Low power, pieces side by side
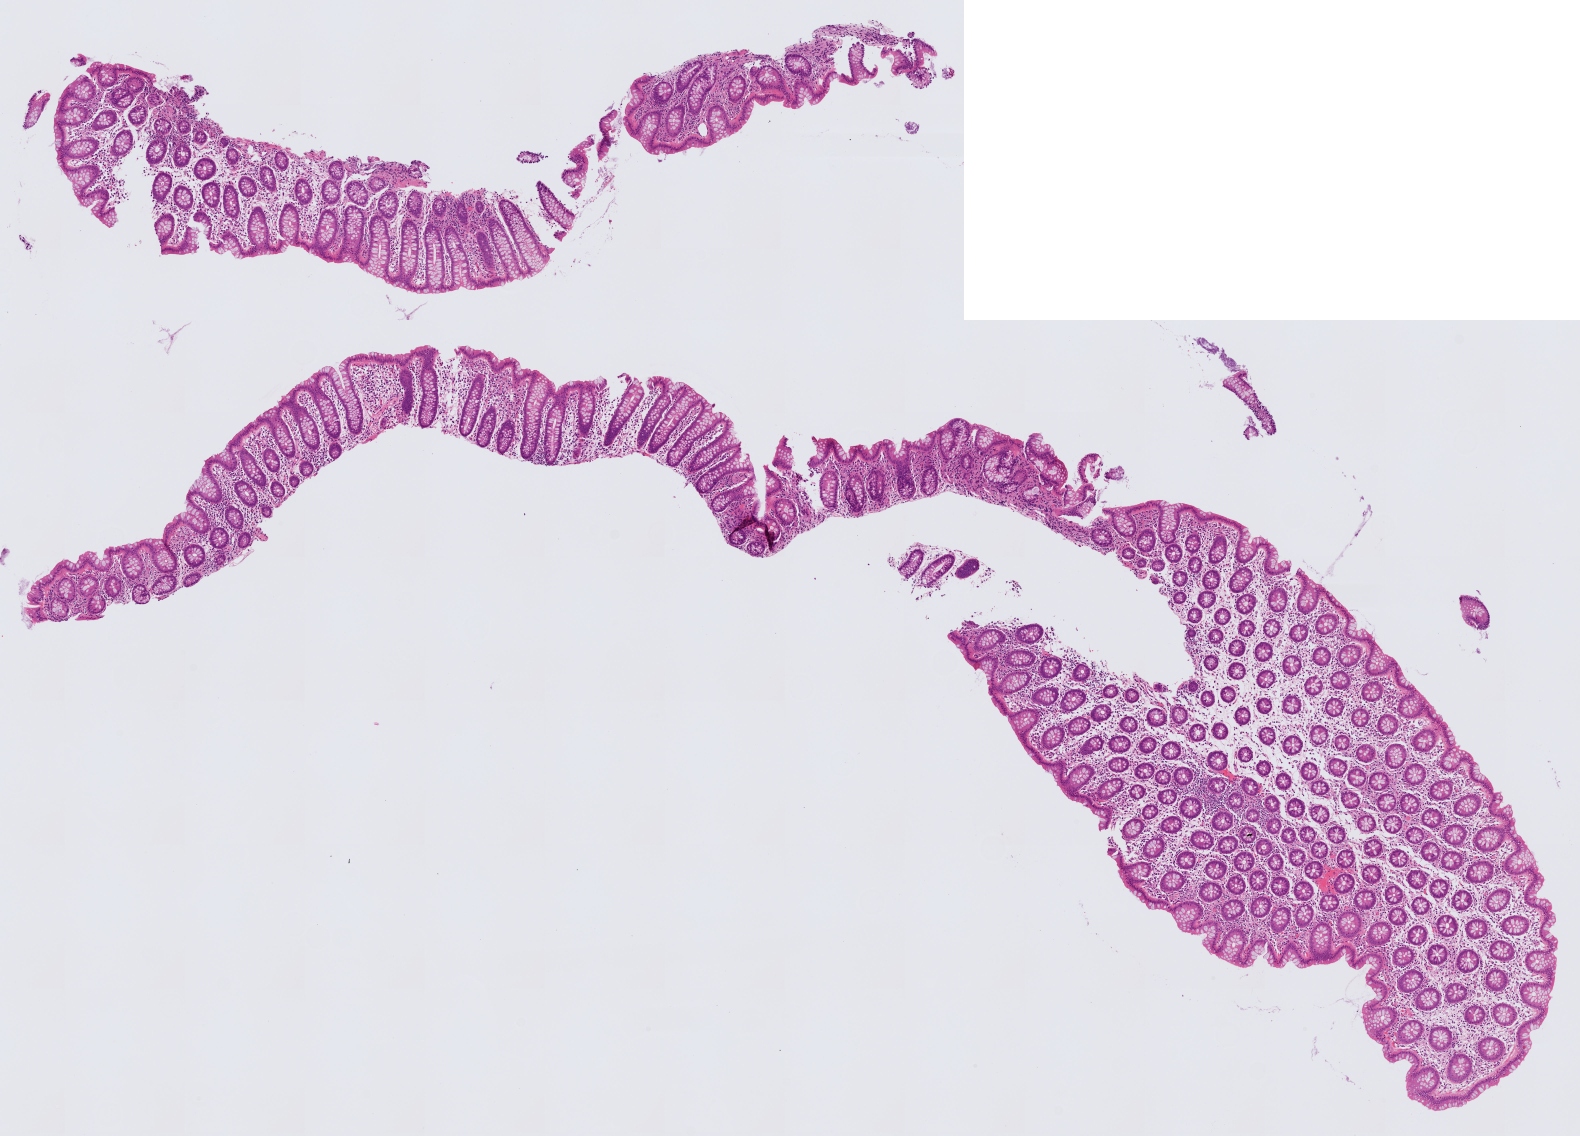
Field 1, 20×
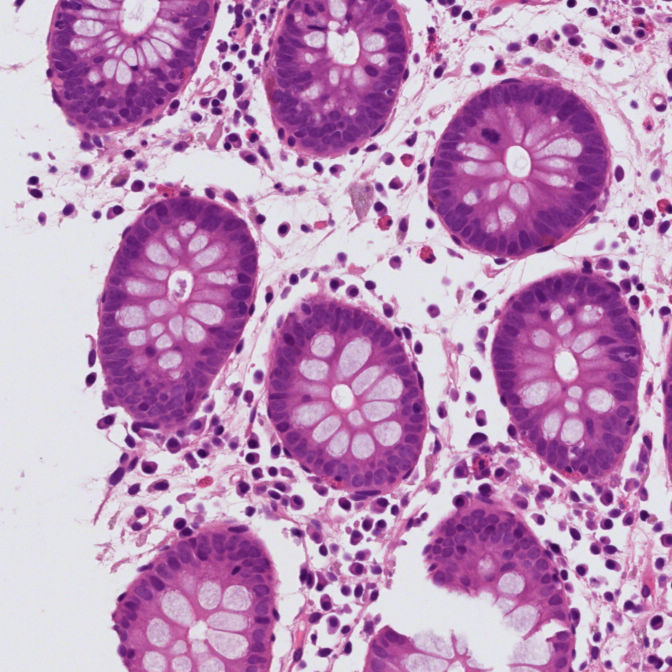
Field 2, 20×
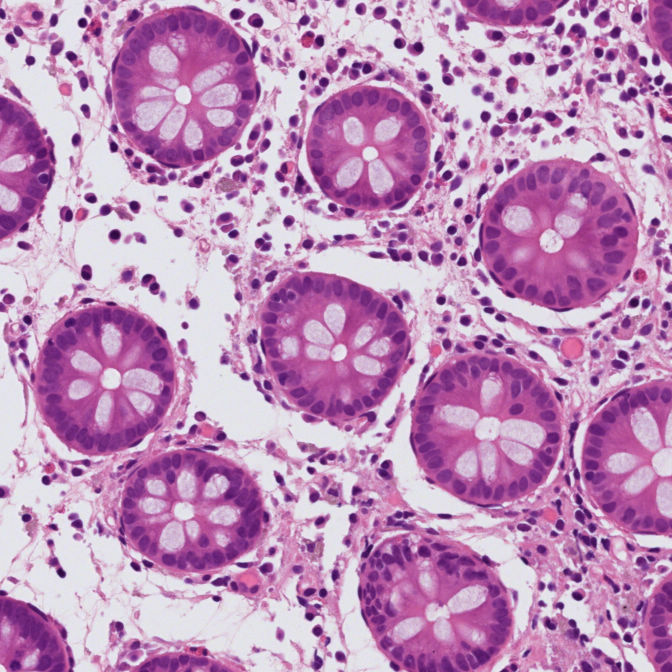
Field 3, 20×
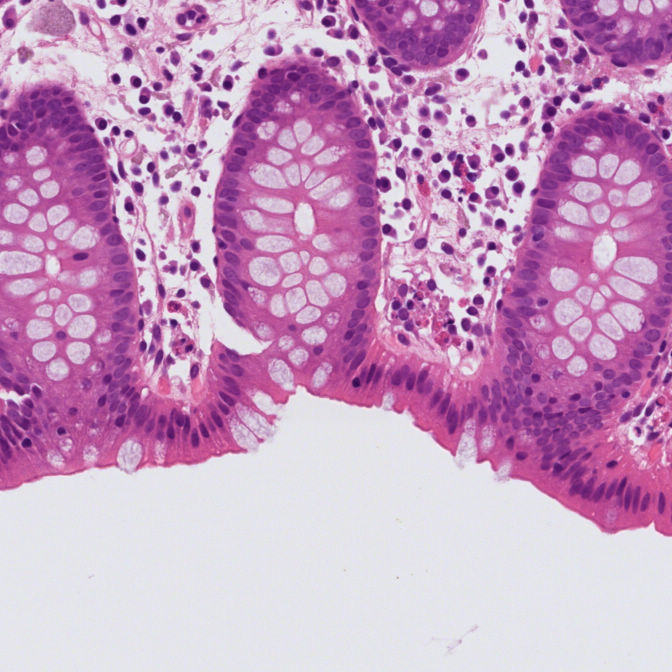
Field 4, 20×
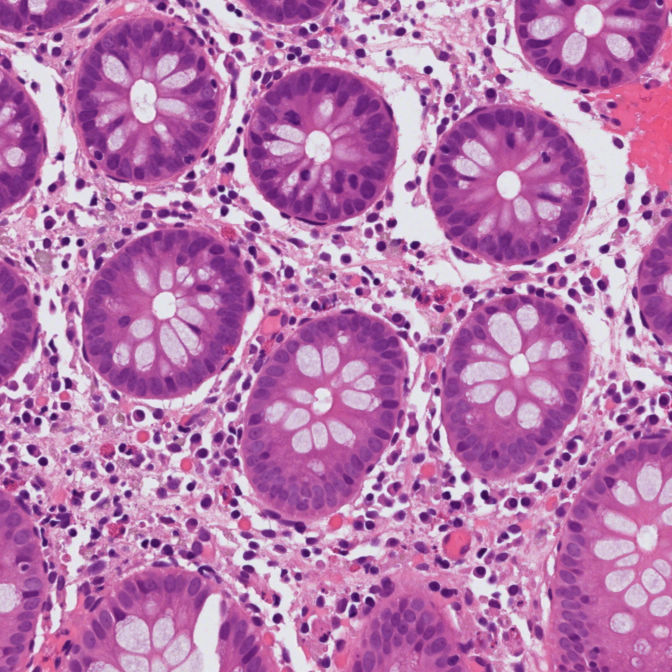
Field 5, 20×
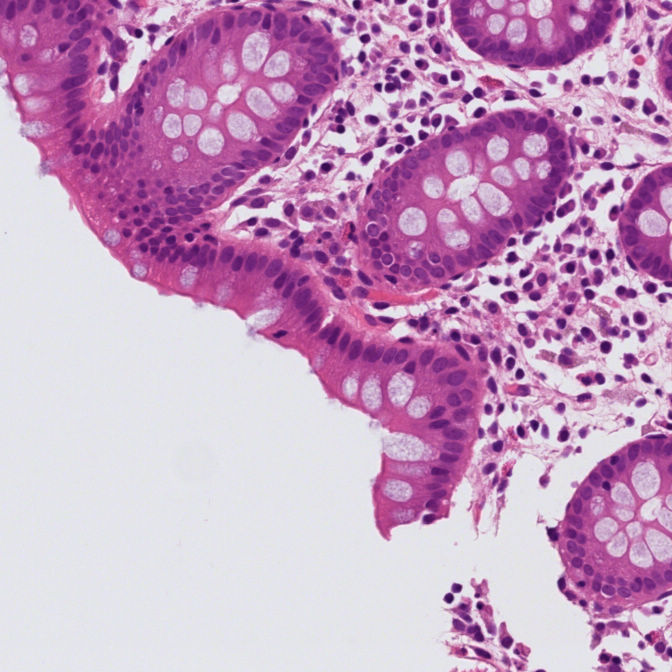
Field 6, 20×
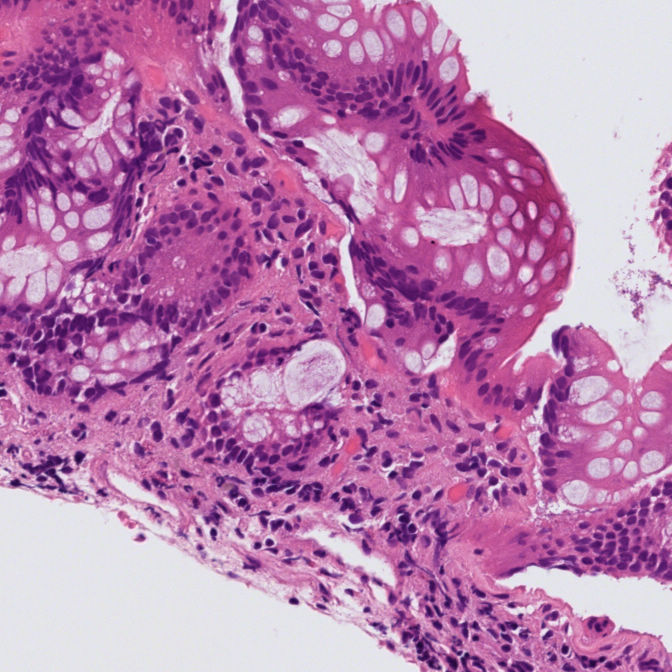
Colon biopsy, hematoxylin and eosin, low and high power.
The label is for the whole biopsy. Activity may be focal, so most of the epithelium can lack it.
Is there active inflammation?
No active colitis: no neutrophils within the epithelium.